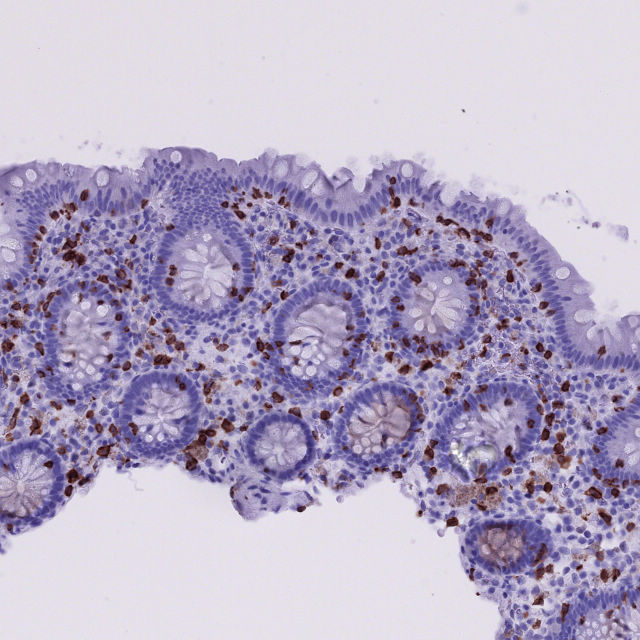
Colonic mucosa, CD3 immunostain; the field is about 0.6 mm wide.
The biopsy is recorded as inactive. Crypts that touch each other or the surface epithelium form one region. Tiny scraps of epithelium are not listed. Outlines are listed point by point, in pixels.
Epithelium makes up about 50% of the tissue, in 11 regions, 3 cut by the border.
Epithelium:
(0, 170) (0, 293) (27, 280) (40, 241) (59, 215) (117, 217) (158, 203) (168, 222) (151, 284) (165, 310) (197, 324) (225, 319) (256, 284) (254, 250) (230, 207) (237, 196) (274, 199) (320, 225) (349, 230) (401, 205) (452, 219) (520, 262) (569, 364) (634, 382) (635, 395) (586, 437) (583, 455) (594, 477) (639, 486) (639, 315) (597, 321) (591, 284) (507, 198) (464, 189) (452, 194) (415, 159) (383, 162) (357, 187) (330, 177) (314, 161) (270, 149) (235, 161) (172, 146) (148, 149) (137, 169) (33, 161)
(94, 281) (71, 282) (54, 292) (49, 302) (43, 385) (52, 407) (98, 398) (129, 353) (130, 315) (113, 293)
(176, 372) (146, 374) (130, 385) (121, 402) (119, 430) (128, 446) (144, 458) (162, 458) (183, 450) (202, 429) (205, 403) (200, 392)
(340, 279) (321, 277) (281, 307) (273, 323) (273, 380) (300, 403) (331, 394) (355, 368) (368, 334) (361, 296)
(410, 389) (382, 382) (343, 402) (334, 430) (335, 446) (343, 459) (377, 469) (390, 464) (416, 441) (422, 409)
(460, 260) (430, 259) (410, 272) (391, 294) (387, 323) (393, 337) (407, 351) (420, 357) (444, 357) (460, 350) (472, 336) (481, 291) (476, 276)
(532, 389) (516, 382) (491, 383) (459, 401) (431, 437) (441, 470) (467, 480) (501, 474) (522, 462) (542, 426) (543, 410)
(37, 441) (21, 442) (0, 453) (0, 522) (11, 527) (36, 526) (55, 514) (64, 501) (64, 466) (53, 450)
(272, 413) (250, 431) (245, 452) (253, 467) (270, 479) (284, 482) (312, 463) (316, 440) (309, 425) (295, 414)
(548, 531) (522, 519) (488, 520) (470, 530) (465, 545) (473, 561) (485, 570) (517, 574) (549, 556) (554, 546)
(639, 585) (581, 593) (561, 609) (551, 639) (639, 639)